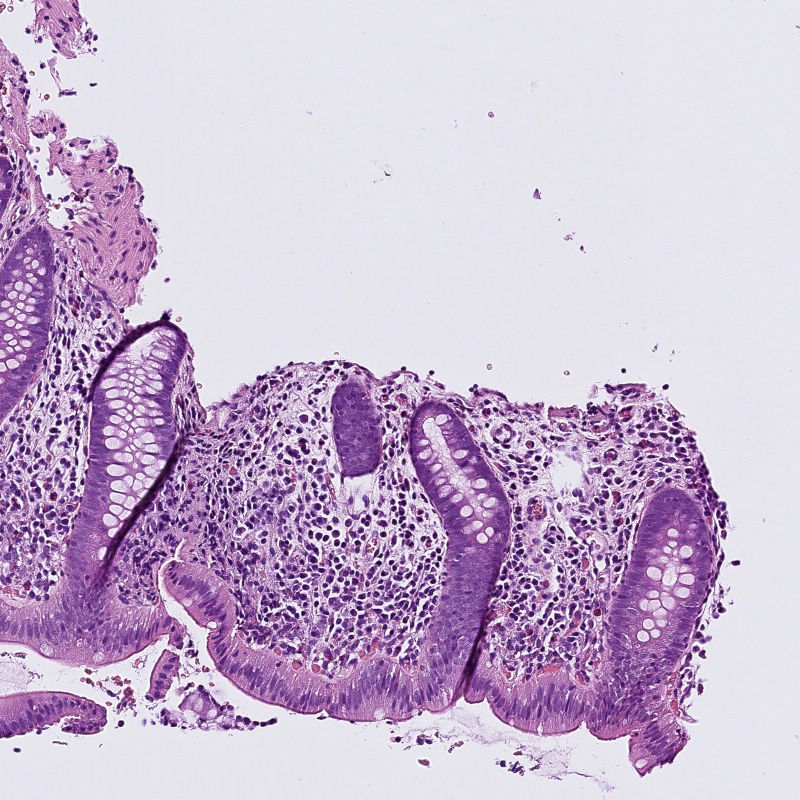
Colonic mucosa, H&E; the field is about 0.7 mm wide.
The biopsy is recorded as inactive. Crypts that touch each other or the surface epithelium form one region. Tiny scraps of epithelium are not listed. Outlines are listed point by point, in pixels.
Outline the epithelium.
41,226 18,241 0,271 0,425 35,382 50,339 57,267 52,236
3,157 0,157 0,222 9,205 15,182 12,165
165,317 128,331 101,362 90,386 84,499 66,543 61,587 38,609 11,605 0,597 0,643 21,645 72,666 115,664 166,636 169,648 149,680 151,702 164,699 179,674 185,630 164,611 122,609 113,567 119,547 162,490 181,451 173,393 188,340; excluding 157,333 158,336 150,344 149,354 147,356 142,356 139,360 132,360 129,355 131,346 143,336 149,333
356,381 340,385 331,401 338,460 343,475 352,479 372,474 383,450 380,418 367,391
162,571 167,593 208,631 206,649 217,670 258,701 348,722 372,722 378,713 405,721 424,711 444,712 460,698 470,704 486,701 500,720 529,734 563,735 584,723 605,741 627,736 629,758 645,775 671,763 685,742 667,709 665,691 703,607 714,554 696,502 678,488 658,491 647,505 605,625 609,656 591,687 565,675 507,683 489,655 488,624 511,538 512,510 458,414 426,399 408,424 408,452 442,517 447,574 429,626 426,662 418,672 409,674 383,658 336,682 296,672 248,648 235,634 235,605 213,575 176,560; excluding 429,418 433,420 435,425 440,430 440,434 445,442 445,446 449,451 448,458 446,458 443,455 440,449 433,448 433,443 424,430 424,423
0,696 0,739 38,730 63,718 70,719 65,731 77,735 98,733 107,722 104,707 71,693 31,691
180,703 182,711 193,713 199,727 215,725 219,731 251,731 261,725 260,722 248,716 235,714 233,705 228,701 220,703 202,684 199,684
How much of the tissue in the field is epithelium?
About 35%.